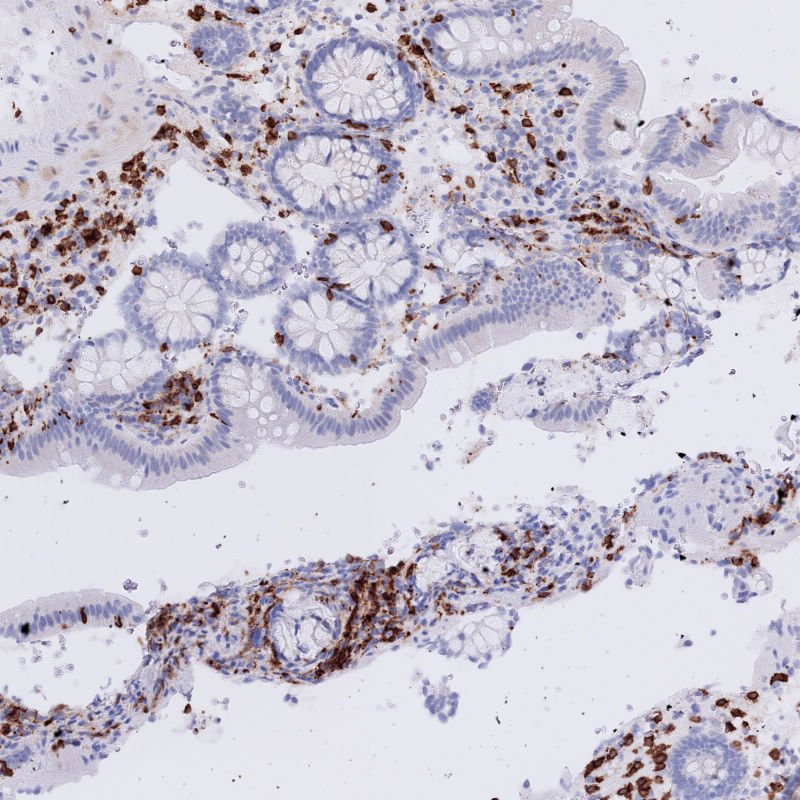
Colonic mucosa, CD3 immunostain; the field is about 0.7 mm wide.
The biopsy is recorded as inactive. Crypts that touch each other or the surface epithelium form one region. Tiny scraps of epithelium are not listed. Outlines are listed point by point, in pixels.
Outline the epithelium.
799,126 758,101 735,98 717,106 708,126 691,135 681,107 645,123 639,116 645,78 633,61 619,60 629,49 607,28 570,19 573,0 499,0 443,10 428,22 421,43 450,77 497,80 550,66 591,73 596,87 583,114 581,153 595,180 647,198 679,236 713,253 693,266 674,251 626,237 600,248 602,276 559,257 522,262 502,280 490,307 420,338 396,359 371,404 352,412 302,398 272,359 226,350 209,375 206,426 180,447 150,448 118,432 102,412 159,394 175,359 205,348 228,324 234,301 268,294 296,261 286,232 260,221 233,223 205,257 164,250 132,270 116,302 124,325 79,339 58,357 47,380 48,413 33,429 16,422 26,389 1,359 14,350 12,329 0,328 0,473 28,477 78,465 95,468 105,485 117,479 123,488 160,490 235,467 261,441 311,449 372,443 400,424 402,410 413,409 429,371 455,368 535,331 577,322 611,328 622,300 606,278 642,285 662,303 657,315 618,335 608,353 632,377 631,386 658,377 667,362 707,335 699,310 685,301 684,279 693,277 710,300 739,302 784,280 799,253 799,172 784,185 759,181 744,192 721,193 721,200 711,192 701,197 695,185 658,172 716,175 738,156 742,128 743,148 772,161 784,153 787,139 799,139; excluding 784,260 776,267 777,275 774,280 772,280 769,276 766,276 762,279 759,277 751,285 746,285 744,283 741,271 742,265 749,263 752,265 752,270 754,273 763,273 766,269 765,261 769,256 778,259 783,255; excluding 638,150 645,160 643,163 637,162 633,166 632,169 638,174 636,176 621,174 620,170 616,166 616,161 628,157 635,150
195,29 187,39 187,47 196,60 206,66 229,70 238,66 249,53 250,40 239,26 217,23
209,0 210,2 228,13 241,17 259,17 271,14 287,8 293,0
216,100 210,118 216,134 222,139 237,137 245,142 253,142 259,131 269,124 268,106 261,98 229,94
363,35 330,40 304,69 307,98 339,125 292,132 265,166 289,208 330,226 313,251 313,277 291,287 273,318 280,351 319,376 369,367 384,312 413,292 425,265 412,234 379,215 405,177 394,146 370,136 415,118 419,85 400,49; excluding 313,296 318,295 324,300 326,304 324,318 330,320 336,325 336,328 332,330 335,331 343,340 344,346 342,348 338,348 335,345 330,336 329,330 322,331 316,327 316,322 320,318 315,312 311,303; excluding 300,171 305,164 315,163 325,168 331,168 335,174 335,180 330,184 326,184 324,188 306,179
483,228 449,231 435,245 432,268 437,284 450,301 469,301 490,285 495,271 491,259 470,264 465,270 452,270 464,253 472,254 475,248 483,249 494,241 494,236
514,376 503,377 496,383 488,382 473,394 468,402 471,412 484,418 488,413 498,408 504,391 513,389 516,381
614,398 610,394 599,393 595,396 583,395 574,401 547,402 541,407 531,409 527,417 537,426 549,431 568,432 574,429 588,429 606,417 611,410
157,604 152,600 144,609 124,595 97,588 56,593 1,612 0,637 22,645 88,627 135,629 146,623
311,583 286,587 249,629 247,643 253,650 294,668 328,655 340,637 340,608
518,619 500,603 481,600 464,608 460,612 461,615 484,612 493,607 495,612 485,615 478,621 472,620 461,629 456,628 456,633 448,639 445,638 447,632 459,622 456,619 444,619 435,635 426,637 422,644 431,652 436,650 447,659 464,655 479,669 485,669 493,658 494,651 499,650 504,654 510,649 511,634
767,571 750,564 737,567 732,575 733,598 738,603 745,604 751,598 769,593 772,590 772,576
155,682 157,687 185,687 187,685 180,675 180,669 172,663 168,663 162,668
431,684 425,690 425,706 442,724 445,724 456,715 460,696 456,691 452,691 449,686 442,683 437,686
674,745 669,755 669,775 674,786 692,799 729,797 747,778 748,759 741,744 724,733 692,731
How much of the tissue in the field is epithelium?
About 40%.